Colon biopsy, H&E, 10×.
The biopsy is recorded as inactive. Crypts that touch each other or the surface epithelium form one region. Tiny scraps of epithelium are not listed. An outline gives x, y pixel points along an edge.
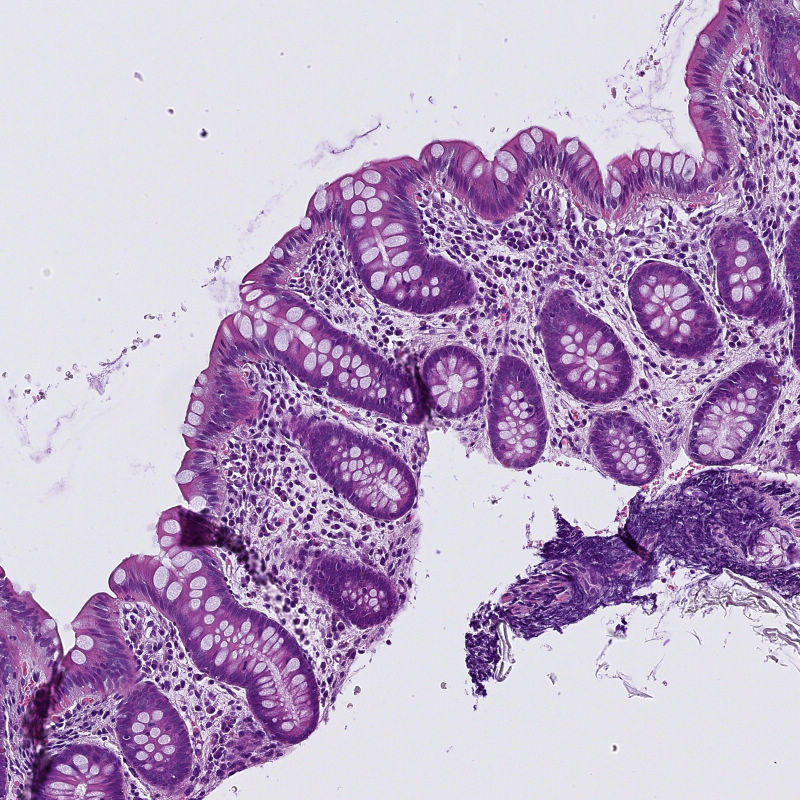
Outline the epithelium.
787,0 721,0 697,36 685,82 688,114 701,143 699,160 682,151 641,146 613,160 604,175 577,138 559,140 547,129 527,128 492,159 466,141 436,140 416,158 374,161 315,193 300,223 243,279 241,307 221,323 208,366 195,381 184,420 187,450 176,475 188,506 175,506 159,519 156,535 163,555 124,559 108,579 109,591 94,595 72,622 76,641 66,652 52,616 30,593 15,587 0,565 0,799 6,799 4,696 17,677 22,649 44,674 33,697 38,717 53,717 85,697 119,692 124,700 116,731 124,758 143,779 167,793 189,776 194,758 187,726 170,701 141,680 122,634 122,603 149,603 172,620 195,665 241,688 256,718 277,741 295,745 316,730 320,692 306,655 280,624 232,596 213,552 225,499 218,452 255,407 241,367 250,360 279,362 304,383 349,406 411,426 432,415 451,420 468,416 482,403 486,377 478,357 455,344 435,350 414,376 333,326 288,289 288,278 317,238 338,231 356,274 374,297 405,312 430,315 468,306 476,288 461,268 426,248 417,196 426,186 450,192 488,220 509,217 530,187 542,181 567,187 609,220 651,196 693,201 728,179 737,154 723,77 753,29 758,30 769,76 799,105 799,19
720,227 713,235 711,248 725,304 738,316 774,324 784,316 786,304 772,281 772,266 763,246 743,225
799,218 790,229 784,250 786,278 794,301 792,357 799,371
506,356 498,363 492,387 488,436 501,464 521,471 541,458 550,424 531,368 518,358
555,292 539,317 545,356 555,377 581,401 594,405 616,401 634,377 627,348 601,318 569,293
643,265 629,283 629,298 646,336 679,358 707,355 718,338 719,325 701,289 677,266
770,363 757,360 735,369 700,405 687,440 687,453 695,462 729,467 747,454 780,394 780,378
289,420 292,435 308,451 319,475 352,506 388,522 413,507 419,492 416,480 388,448 342,424 301,416
602,415 589,433 589,444 599,464 617,482 645,490 663,464 651,434 627,413
799,426 790,436 786,450 786,457 790,465 799,471
312,563 309,576 314,589 357,627 381,624 395,613 399,602 384,575 331,551
769,518 753,531 746,541 746,547 754,562 765,569 780,571 795,562 799,557 799,550 792,529 783,522
119,759 94,744 72,744 45,762 31,786 31,799 127,799
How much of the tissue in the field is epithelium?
About 45%.